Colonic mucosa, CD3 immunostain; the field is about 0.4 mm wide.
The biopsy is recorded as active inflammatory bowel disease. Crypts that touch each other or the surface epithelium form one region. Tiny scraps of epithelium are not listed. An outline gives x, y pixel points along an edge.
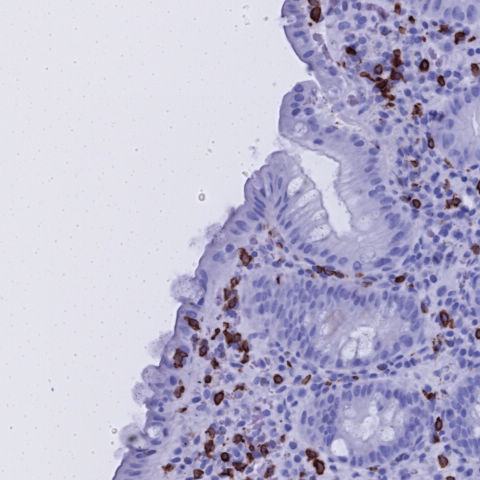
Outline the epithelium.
(321, 0) (284, 0) (281, 5) (285, 39) (314, 78) (297, 82) (283, 96) (277, 133) (294, 148) (337, 164) (331, 185) (348, 217) (348, 228) (339, 231) (332, 223) (324, 193) (302, 165) (300, 154) (277, 149) (243, 185) (243, 201) (207, 230) (194, 273) (180, 275) (173, 284) (173, 298) (179, 304) (174, 325) (156, 343) (158, 363) (142, 370) (132, 390) (134, 402) (146, 410) (141, 422) (130, 424) (120, 435) (124, 451) (112, 479) (163, 479) (163, 459) (186, 391) (185, 370) (210, 296) (249, 236) (273, 228) (303, 258) (357, 278) (396, 266) (413, 246) (414, 225) (393, 194) (382, 146) (368, 133) (336, 119) (345, 90) (330, 53) (313, 32)
(403, 0) (425, 18) (467, 25) (479, 23) (479, 0)
(479, 83) (455, 94) (434, 116) (437, 146) (457, 166) (479, 164)
(242, 289) (253, 327) (324, 369) (367, 369) (428, 338) (418, 301) (402, 291) (269, 269) (251, 273)
(424, 398) (390, 380) (363, 381) (306, 405) (297, 427) (330, 462) (367, 469) (413, 445) (429, 420)
(479, 368) (456, 387) (444, 409) (449, 438) (469, 458) (479, 458)
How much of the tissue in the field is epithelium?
About 50%.